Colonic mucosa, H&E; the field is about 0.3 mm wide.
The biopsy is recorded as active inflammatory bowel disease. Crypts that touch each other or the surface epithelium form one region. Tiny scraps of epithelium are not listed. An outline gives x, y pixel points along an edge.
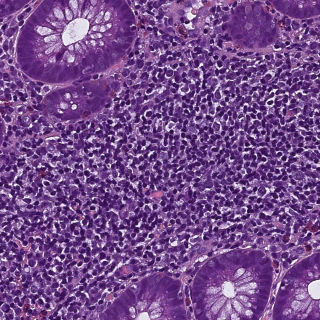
Epithelium:
(45, 0) (21, 32) (18, 61) (35, 79) (72, 83) (46, 97) (47, 115) (62, 122) (90, 117) (115, 88) (109, 79) (91, 76) (126, 56) (137, 35) (135, 17) (124, 0); excluding (86, 20) (88, 22) (88, 29) (86, 34) (79, 40) (76, 40) (69, 44) (65, 44) (63, 41) (63, 34) (67, 26) (73, 23) (76, 19)
(224, 24) (233, 42) (251, 50) (266, 48) (275, 42) (280, 33) (267, 10) (258, 4) (242, 4)
(266, 0) (279, 11) (298, 19) (319, 15) (319, 0)
(269, 259) (256, 250) (235, 250) (211, 258) (198, 271) (191, 288) (196, 318) (260, 319) (274, 279)
(319, 252) (297, 264) (285, 276) (276, 298) (273, 319) (319, 319) (319, 297) (315, 298) (309, 292) (309, 285) (319, 281)
(181, 284) (164, 274) (151, 275) (129, 288) (99, 319) (140, 319) (143, 313) (149, 319) (188, 319)
Epithelium makes up about 25% of the tissue, in 6 regions, 5 cut by the border.